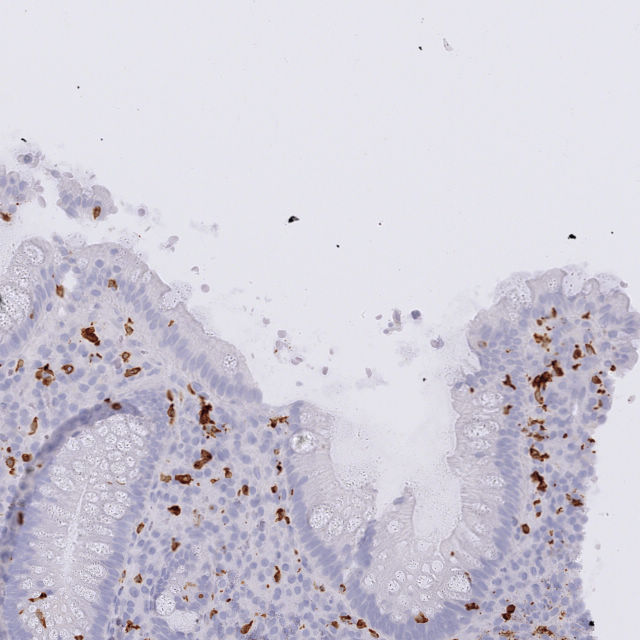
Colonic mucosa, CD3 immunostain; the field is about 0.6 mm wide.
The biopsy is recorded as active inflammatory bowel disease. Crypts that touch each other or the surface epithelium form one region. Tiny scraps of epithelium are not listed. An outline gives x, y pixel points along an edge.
Epithelium makes up about 55% of the tissue, in 6 regions, 5 cut by the border.
Epithelium:
(2, 260) (0, 363) (28, 344) (57, 300) (65, 300) (72, 314) (85, 310) (92, 317) (110, 302) (216, 399) (239, 409) (263, 403) (245, 356) (214, 333) (204, 315) (187, 308) (191, 287) (164, 283) (134, 251) (132, 239) (88, 244) (78, 233) (54, 233) (50, 241) (32, 236)
(0, 162) (0, 202) (20, 205) (31, 201) (44, 191) (38, 178) (36, 179) (31, 174) (23, 175) (19, 171) (8, 170)
(45, 169) (46, 176) (56, 182) (57, 205) (68, 218) (98, 222) (118, 211) (111, 192) (103, 185) (85, 186) (69, 171) (62, 172) (55, 167)
(606, 274) (577, 285) (574, 266) (515, 273) (496, 286) (493, 304) (469, 324) (466, 345) (477, 365) (452, 373) (451, 449) (441, 471) (448, 482) (457, 481) (459, 508) (446, 509) (442, 523) (426, 534) (416, 524) (417, 486) (406, 485) (378, 515) (376, 471) (341, 469) (334, 461) (338, 416) (305, 399) (285, 405) (280, 466) (300, 547) (350, 609) (380, 634) (452, 639) (463, 633) (512, 550) (528, 488) (523, 443) (531, 331) (578, 313) (602, 328) (614, 372) (637, 362) (639, 313)
(167, 388) (85, 408) (51, 434) (14, 530) (10, 639) (105, 639) (172, 436)
(204, 543) (178, 544) (161, 563) (149, 591) (149, 634) (143, 639) (197, 639) (214, 592) (212, 553)